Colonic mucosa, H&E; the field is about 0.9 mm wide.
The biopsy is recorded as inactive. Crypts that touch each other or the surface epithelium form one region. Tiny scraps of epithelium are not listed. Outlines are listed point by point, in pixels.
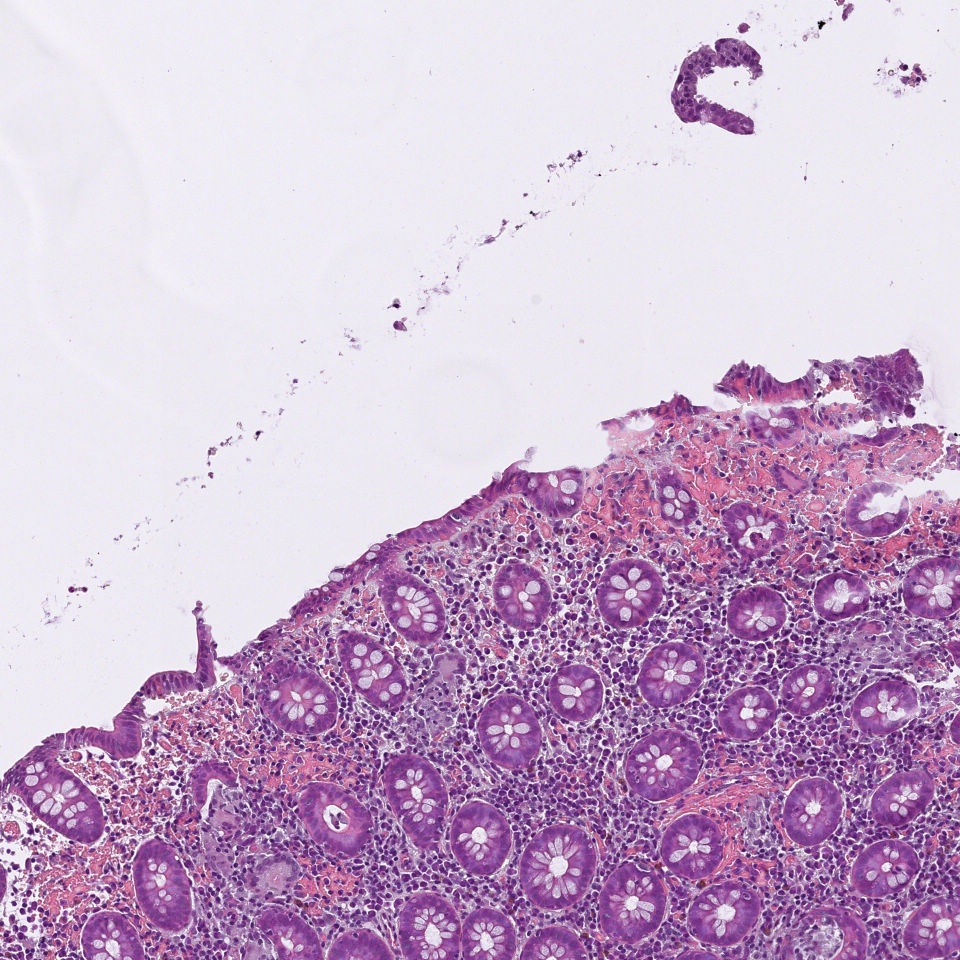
Epithelium makes up about 35% of the tissue, in 40 regions, 9 cut by the border.
Epithelium:
724,38 713,47 705,46 684,61 671,93 671,102 679,118 687,123 711,123 731,133 747,135 754,125 748,117 711,102 697,90 698,80 712,74 715,67 742,66 754,76 761,74 761,57 754,48 743,41
924,378 915,360 898,352 878,357 859,355 850,362 843,359 827,362 809,359 810,366 806,373 786,382 780,381 760,365 741,363 728,372 721,389 727,395 744,402 770,406 767,416 749,412 747,426 757,442 779,450 792,445 803,426 802,416 794,403 811,400 823,389 826,378 836,381 842,376 849,376 869,400 874,412 874,429 868,433 856,433 854,437 864,446 878,448 886,445 898,434 899,429 894,422 901,415 909,416 914,413 911,399 921,387
584,474 573,466 536,472 522,468 518,462 512,464 460,506 439,518 401,531 373,545 351,564 334,569 327,582 307,593 291,609 288,619 280,619 233,655 217,654 218,644 212,636 211,626 203,617 203,603 198,601 192,611 197,636 193,672 181,669 153,675 113,719 111,730 82,726 48,737 0,779 0,795 16,794 37,818 72,840 84,844 97,841 105,826 103,810 88,787 59,763 62,751 96,747 114,761 135,756 141,748 143,729 148,720 144,704 147,699 165,699 209,688 217,678 216,662 236,675 245,674 254,658 269,654 275,645 294,634 301,622 328,612 348,590 361,584 376,585 387,617 405,638 422,644 435,641 446,622 442,602 433,589 402,568 403,553 414,546 450,539 506,496 523,496 552,518 570,516 582,504 586,483
665,468 656,480 656,509 667,523 676,527 689,525 698,515 697,496 689,480 677,470
674,400 674,406 678,415 680,415 682,413 687,415 693,415 694,414 704,414 708,412 711,413 714,412 713,410 706,406 692,405 685,397 681,395 676,397
740,502 724,514 724,531 742,556 751,560 762,557 786,539 787,524 781,514 769,507
885,482 869,482 855,492 848,504 847,521 852,530 862,536 877,538 898,530 908,518 911,507 906,497 895,512 886,511 868,518 863,517 871,510 867,504 875,494 892,496 897,491 894,486
342,638 339,657 354,688 380,708 397,707 407,695 407,683 398,662 365,634 352,632
513,562 495,578 495,604 507,623 523,630 538,627 550,611 552,595 548,584 533,567
639,559 613,564 602,576 596,592 599,609 605,619 617,627 629,629 643,623 657,610 663,596 658,574
760,586 734,598 728,611 730,629 741,638 753,642 775,634 787,616 778,594
819,582 814,593 814,605 818,613 830,621 850,618 861,613 868,605 870,591 863,580 855,575 834,573
959,559 941,556 916,565 903,583 903,600 908,609 930,619 958,610
225,764 216,760 203,761 190,774 192,793 199,806 204,806 207,802 211,780 218,780 233,789 236,787 236,776
268,666 256,686 260,705 276,724 292,734 305,736 321,733 333,724 338,702 331,688 318,675 285,657
401,756 387,770 385,792 413,843 427,851 442,837 448,794 432,765 416,756
502,695 486,705 479,720 478,732 482,746 492,760 501,766 517,768 526,765 539,752 542,732 532,709 525,702 512,695
573,665 560,669 552,678 549,698 559,714 579,722 597,713 603,701 604,689 598,674 592,669
679,731 654,733 639,742 626,758 627,781 645,798 672,798 694,783 702,756 697,744
681,643 659,646 641,667 638,684 653,706 666,709 686,701 704,678 701,657
759,687 747,687 735,692 722,706 719,713 721,726 735,739 751,741 759,738 775,722 778,715 776,704 768,692
826,669 806,665 790,674 782,688 783,703 788,710 805,716 824,707 834,690 833,679
915,690 903,681 880,681 858,696 852,706 852,716 867,734 890,734 904,725 916,709 918,696
149,841 134,861 137,898 156,926 176,932 189,922 191,888 174,851 161,841
313,784 300,800 300,814 310,834 336,855 357,855 373,834 369,812 337,785
402,912 399,939 407,959 459,959 460,955 464,959 512,959 517,938 513,925 493,909 480,909 461,921 447,901 433,893 423,893
473,802 465,806 454,820 452,849 469,872 487,875 504,863 510,851 512,835 498,811
578,828 567,825 548,828 523,854 520,884 537,905 558,910 573,904 585,893 597,855 589,837
628,865 609,879 600,897 600,923 616,939 636,942 652,933 663,920 667,894 656,874
688,815 668,829 662,840 661,854 666,866 674,873 696,880 717,869 724,857 723,834 713,821 701,815
744,883 726,881 695,899 689,911 689,923 697,938 725,947 739,941 756,924 761,902 757,893
825,780 809,779 801,782 788,797 784,808 785,830 802,846 824,841 841,820 842,799 836,788
909,846 892,840 871,846 854,865 854,885 862,893 876,898 901,892 920,867 916,854
931,776 913,771 890,778 872,799 871,812 875,819 887,826 898,826 917,817 933,798 935,785
87,925 83,933 86,959 145,959 135,929 120,914 104,912
258,921 263,939 275,947 279,959 324,959 316,934 297,916 275,908
328,958 393,959 390,951 378,936 364,931 350,932 340,938 331,949
520,959 586,958 575,935 561,927 549,927 540,930 528,941
778,951 779,959 865,959 867,936 861,924 848,913 815,907 801,915 784,933
959,898 932,899 912,916 904,934 904,943 910,952 922,958 938,958 959,950